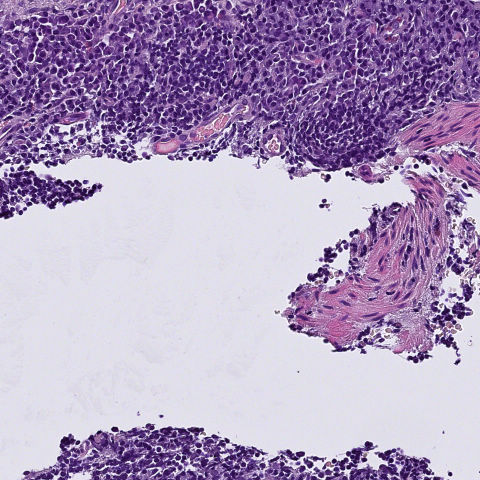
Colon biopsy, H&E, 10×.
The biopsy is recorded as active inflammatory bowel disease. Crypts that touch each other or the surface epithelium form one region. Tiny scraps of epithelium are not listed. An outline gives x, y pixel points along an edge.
There is no epithelium in this field.